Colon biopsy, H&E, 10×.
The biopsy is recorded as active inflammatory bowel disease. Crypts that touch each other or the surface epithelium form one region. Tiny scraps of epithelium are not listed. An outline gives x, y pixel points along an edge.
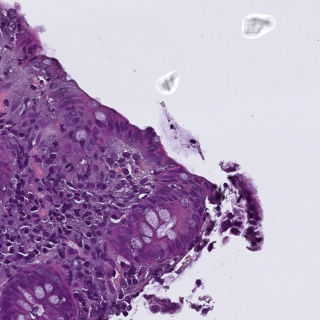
Epithelium:
(0, 0) (0, 40) (5, 39) (30, 78) (43, 84) (55, 107) (50, 132) (53, 147) (72, 159) (86, 160) (113, 145) (124, 145) (139, 152) (153, 174) (152, 194) (115, 227) (109, 239) (112, 250) (136, 265) (168, 261) (185, 253) (201, 234) (210, 182) (171, 157) (155, 130) (136, 126) (86, 93) (58, 60) (46, 53) (25, 19)
(233, 175) (229, 181) (245, 202) (246, 230) (243, 237) (247, 242) (246, 248) (250, 252) (257, 252) (263, 248) (265, 240) (262, 225) (264, 211) (251, 182) (243, 175)
(77, 308) (64, 275) (54, 267) (37, 265) (20, 272) (5, 287) (0, 319) (74, 319)
Epithelium makes up about 40% of the tissue, in 3 regions, 2 cut by the border.